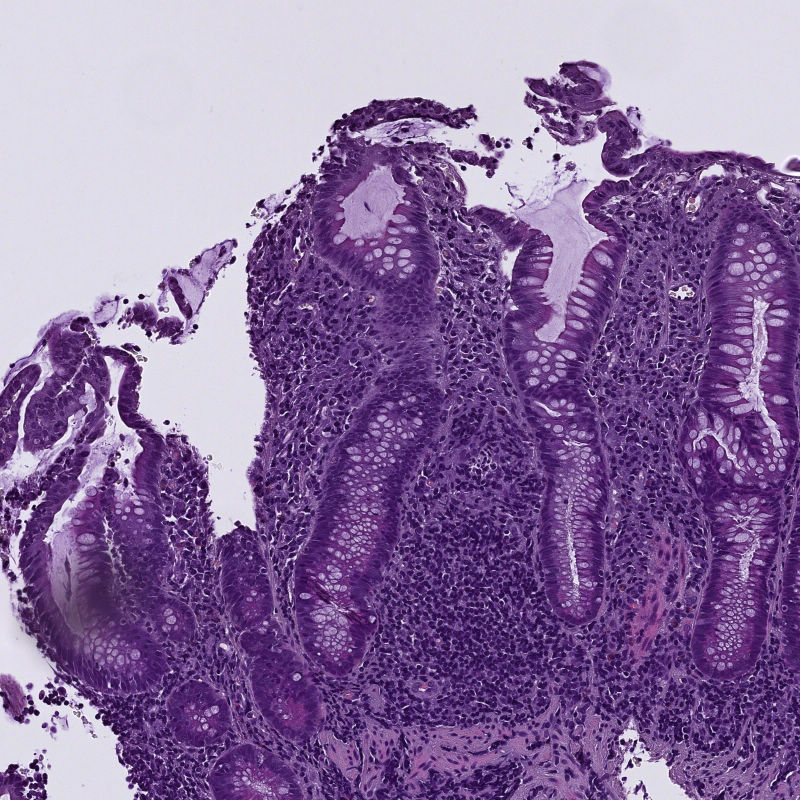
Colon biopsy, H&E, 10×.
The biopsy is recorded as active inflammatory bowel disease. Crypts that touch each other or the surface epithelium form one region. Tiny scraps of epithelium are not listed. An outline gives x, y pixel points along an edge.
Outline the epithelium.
(471, 105) (451, 111) (419, 97) (373, 100) (343, 114) (312, 200) (318, 253) (375, 297) (392, 359) (328, 465) (314, 532) (295, 567) (302, 644) (338, 677) (358, 665) (376, 627) (374, 591) (399, 538) (404, 490) (440, 430) (444, 404) (434, 379) (439, 256) (412, 173) (415, 158) (444, 144) (391, 146) (352, 133) (408, 117) (460, 128) (476, 119); excluding (387, 169) (401, 192) (390, 218) (370, 233) (349, 235) (345, 231) (346, 200) (374, 171)
(587, 61) (563, 63) (560, 78) (550, 85) (543, 79) (528, 80) (531, 91) (524, 97) (525, 104) (542, 116) (540, 124) (563, 145) (586, 142) (595, 127) (606, 135) (601, 157) (612, 178) (582, 203) (588, 222) (604, 238) (585, 258) (562, 315) (545, 291) (553, 262) (550, 238) (497, 209) (479, 206) (475, 210) (502, 242) (520, 250) (510, 283) (514, 308) (503, 322) (503, 352) (543, 471) (538, 550) (547, 596) (560, 619) (576, 627) (597, 616) (604, 594) (602, 526) (611, 498) (596, 408) (583, 385) (583, 374) (612, 308) (628, 250) (627, 233) (613, 217) (611, 203) (658, 173) (688, 171) (712, 160) (784, 175) (773, 163) (734, 150) (679, 152) (654, 146) (627, 158) (627, 152) (641, 143) (622, 113) (602, 111) (613, 103) (604, 95) (603, 84) (590, 77) (598, 66)
(446, 148) (447, 152) (455, 161) (465, 161) (470, 164) (480, 166) (484, 165) (487, 169) (486, 174) (489, 177) (494, 173) (494, 169) (498, 161) (495, 158) (482, 156) (479, 158) (477, 154) (472, 151) (465, 151) (460, 149) (455, 149) (451, 151) (448, 147)
(750, 200) (734, 201) (719, 222) (705, 284) (708, 358) (676, 445) (712, 536) (692, 656) (721, 681) (748, 672) (765, 643) (781, 493) (799, 450) (799, 266)
(70, 317) (45, 334) (50, 374) (34, 390) (42, 370) (31, 364) (0, 395) (0, 467) (20, 441) (31, 452) (48, 450) (73, 419) (84, 420) (70, 461) (26, 524) (18, 566) (50, 662) (101, 691) (141, 692) (159, 682) (165, 658) (115, 604) (105, 527) (158, 636) (189, 640) (195, 618) (161, 583) (173, 558) (158, 485) (164, 441) (139, 411) (134, 358) (102, 346) (89, 317); excluding (110, 360) (114, 367) (122, 371) (118, 388) (118, 412) (123, 422) (135, 433) (140, 451) (134, 460) (129, 479) (122, 479) (116, 469) (107, 468) (103, 476) (86, 492) (84, 499) (71, 512) (68, 533) (74, 557) (74, 572) (68, 588) (58, 593) (51, 576) (53, 552) (47, 536) (63, 505) (79, 491) (82, 472) (92, 452) (92, 446) (106, 428) (106, 403) (112, 385) (108, 364)
(128, 312) (127, 323) (138, 324) (148, 337) (157, 334) (159, 338) (169, 338) (172, 344) (176, 344) (184, 333) (184, 324) (176, 318) (159, 319) (150, 306) (139, 303)
(170, 276) (167, 279) (169, 289) (181, 312) (188, 320) (190, 320) (193, 316) (193, 309) (191, 305) (186, 302) (183, 289) (178, 280) (175, 277)
(799, 488) (798, 503) (792, 524) (790, 543) (788, 546) (788, 552) (783, 570) (783, 583) (781, 595) (781, 615) (784, 620) (784, 654) (788, 663) (799, 671)
(241, 527) (226, 535) (219, 545) (222, 589) (230, 616) (242, 631) (241, 644) (251, 666) (254, 698) (266, 720) (281, 735) (294, 741) (307, 740) (322, 718) (319, 695) (298, 655) (274, 633) (273, 594) (267, 562) (257, 537)
(193, 681) (169, 700) (169, 722) (180, 741) (194, 747) (206, 747) (221, 740) (231, 724) (231, 712) (227, 703) (207, 683)
(210, 776) (216, 799) (303, 799) (292, 770) (271, 752) (251, 745) (226, 754)
(0, 773) (0, 799) (29, 799) (25, 793) (25, 781) (21, 776) (11, 771)
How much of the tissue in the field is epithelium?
About 40%.